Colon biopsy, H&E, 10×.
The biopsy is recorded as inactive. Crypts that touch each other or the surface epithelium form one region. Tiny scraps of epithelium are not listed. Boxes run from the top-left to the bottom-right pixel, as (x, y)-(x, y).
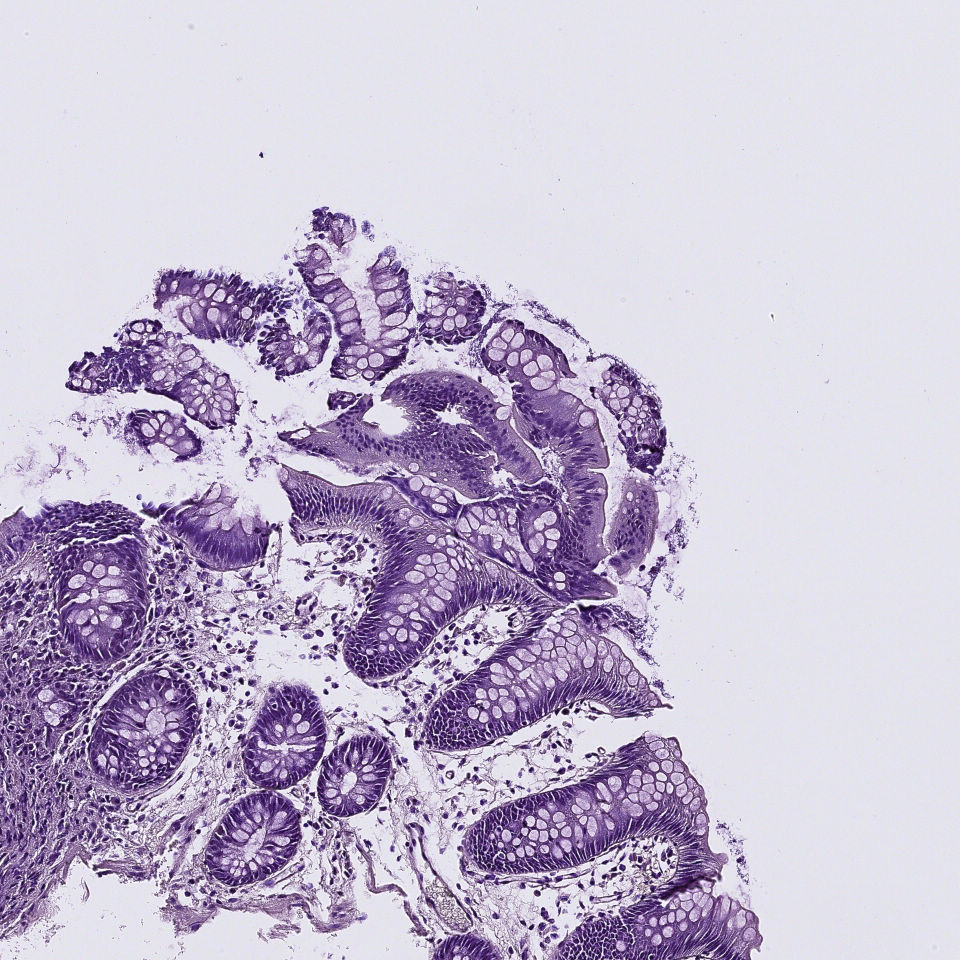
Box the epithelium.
(257, 205)-(415, 385)
(65, 318)-(239, 428)
(153, 272)-(291, 344)
(278, 320)-(661, 753)
(417, 271)-(487, 345)
(592, 363)-(668, 476)
(0, 500)-(150, 664)
(125, 409)-(203, 462)
(141, 498)-(271, 571)
(28, 677)-(81, 749)
(89, 670)-(200, 794)
(205, 683)-(393, 887)
(459, 734)-(762, 959)
(433, 934)-(501, 959)
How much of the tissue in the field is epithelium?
About 55%.